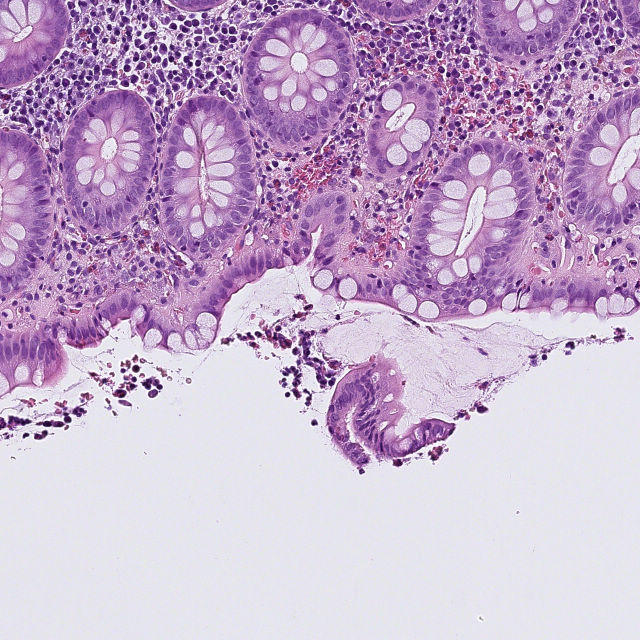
Colonic mucosa, H&E; the field is about 0.6 mm wide.
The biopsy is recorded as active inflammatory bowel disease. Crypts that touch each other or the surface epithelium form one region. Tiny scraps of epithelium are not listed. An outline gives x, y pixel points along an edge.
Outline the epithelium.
61,0 0,0 0,88 30,81 57,56 70,24
132,91 109,92 88,104 63,147 68,205 76,219 99,233 128,223 151,179 154,124 149,107
215,96 190,99 176,116 161,180 166,235 203,263 245,231 258,196 245,124 228,102
169,0 183,9 193,11 209,9 227,1 227,0
315,10 291,11 272,21 245,58 243,85 255,119 275,143 290,149 311,142 337,119 353,84 348,37
361,8 366,12 380,18 383,18 390,21 395,21 396,20 406,20 419,16 427,12 435,4 437,0 357,0
415,78 383,89 367,134 368,160 386,178 401,175 418,161 437,128 436,95
479,27 494,52 508,60 529,60 554,49 580,0 480,0
639,89 607,103 585,127 570,155 562,185 564,205 571,222 594,235 618,230 639,218 639,158 620,181 608,180 631,137
619,0 627,25 634,36 639,39 639,0
639,279 631,286 612,287 568,275 548,281 522,270 523,240 535,206 533,178 519,148 486,138 464,148 430,185 416,210 406,253 392,269 346,271 341,242 350,203 340,193 317,196 303,211 290,244 263,242 231,261 193,305 190,323 168,322 156,308 126,292 79,315 25,330 2,330 0,399 17,387 51,385 68,366 64,345 96,347 125,320 143,339 157,332 159,349 169,351 173,336 185,345 188,334 197,348 207,349 234,294 268,270 303,262 316,274 330,273 328,288 337,293 343,282 351,281 354,301 381,304 407,316 432,303 441,321 502,310 510,296 515,297 515,312 595,313 601,300 613,297 630,301 637,311; excluding 513,192 511,200 515,205 514,210 505,217 487,219 461,254 455,248 447,254 439,254 433,250 435,242 432,238 442,235 439,228 441,221 436,217 437,213 465,213 479,187 489,193 499,190
0,130 0,300 19,293 35,276 54,217 42,151 24,134
326,414 331,438 354,462 366,459 364,447 391,460 446,440 454,431 452,424 431,418 413,424 402,434 395,432 406,411 401,402 403,381 398,368 386,358 371,357 338,385
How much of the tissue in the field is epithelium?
About 45%.